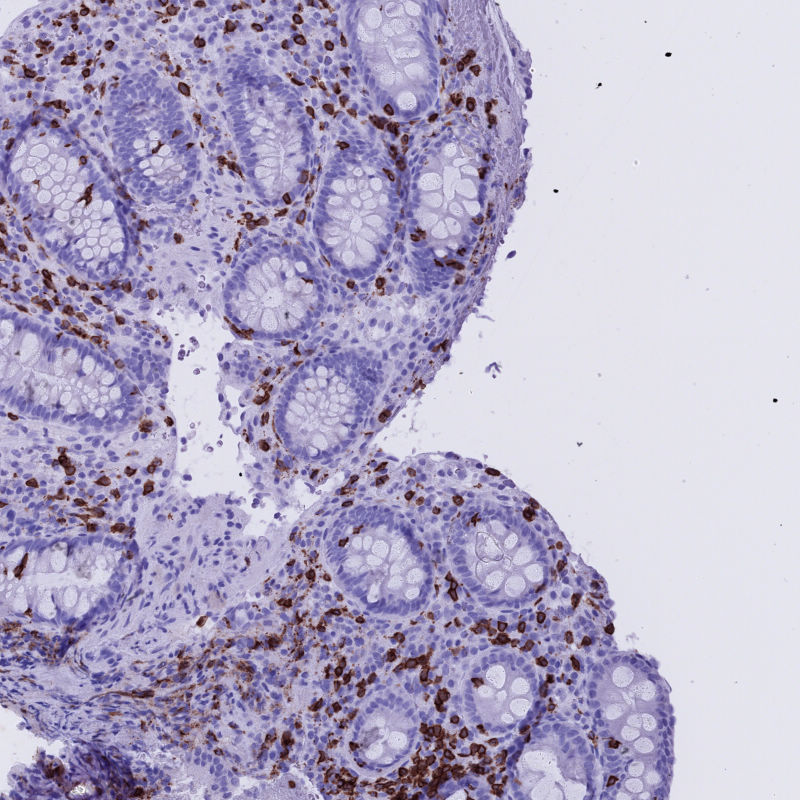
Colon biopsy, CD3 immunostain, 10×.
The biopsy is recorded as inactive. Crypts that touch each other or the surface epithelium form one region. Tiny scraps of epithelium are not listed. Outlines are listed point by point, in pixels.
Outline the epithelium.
(0, 74) (1, 191) (57, 264) (94, 285) (116, 282) (133, 256) (124, 203) (61, 119) (7, 104)
(135, 73) (104, 102) (110, 149) (137, 197) (175, 204) (198, 182) (202, 152) (177, 89) (155, 73)
(245, 49) (222, 68) (218, 93) (250, 190) (265, 207) (283, 209) (309, 195) (313, 121) (294, 88)
(339, 122) (312, 219) (327, 263) (349, 279) (373, 277) (389, 256) (403, 214) (413, 290) (428, 297) (445, 288) (463, 269) (487, 222) (493, 173) (489, 149) (464, 128) (445, 133) (414, 160) (407, 188) (374, 135) (350, 120)
(340, 0) (347, 47) (375, 105) (405, 121) (424, 115) (441, 90) (435, 33) (449, 24) (452, 0)
(269, 239) (231, 273) (222, 287) (220, 304) (232, 329) (244, 339) (290, 342) (324, 317) (328, 291) (319, 266) (307, 252) (286, 239)
(0, 304) (0, 402) (35, 422) (124, 434) (141, 416) (137, 384) (159, 386) (169, 376) (172, 361) (162, 351) (135, 347) (115, 363) (93, 345)
(383, 355) (345, 348) (301, 364) (273, 412) (284, 450) (306, 465) (348, 453) (361, 439) (390, 376)
(343, 511) (328, 527) (322, 549) (335, 584) (376, 616) (413, 618) (435, 587) (433, 560) (415, 528) (380, 502)
(477, 495) (467, 501) (449, 531) (447, 550) (453, 571) (487, 609) (525, 608) (552, 581) (549, 549) (512, 507)
(135, 544) (97, 533) (0, 545) (0, 617) (84, 631) (121, 602) (137, 561)
(168, 761) (164, 781) (176, 784) (185, 778) (185, 788) (201, 789) (205, 799) (228, 799) (240, 786) (240, 773) (231, 763) (201, 745) (190, 743)
(391, 689) (372, 698) (351, 724) (349, 752) (357, 767) (372, 775) (385, 774) (404, 762) (420, 734) (415, 702)
(472, 666) (461, 694) (468, 723) (483, 736) (528, 729) (507, 761) (514, 799) (670, 799) (675, 708) (665, 678) (642, 656) (620, 651) (590, 669) (586, 702) (603, 757) (601, 785) (584, 734) (564, 719) (542, 718) (545, 689) (532, 662) (497, 650)
(418, 799) (492, 799) (492, 795) (480, 780) (469, 775) (453, 775)
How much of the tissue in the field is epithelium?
About 40%.